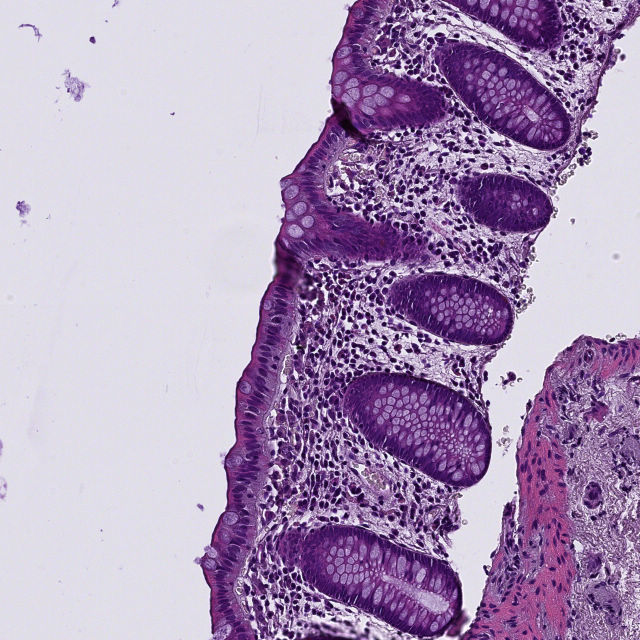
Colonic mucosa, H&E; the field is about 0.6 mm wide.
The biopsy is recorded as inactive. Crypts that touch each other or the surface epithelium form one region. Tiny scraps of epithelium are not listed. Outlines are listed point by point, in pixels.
Epithelium makes up about 40% of the tissue, in 7 regions, 3 cut by the border.
Epithelium:
390,0 358,0 349,9 332,57 333,112 318,140 281,183 284,216 275,241 275,275 260,302 251,359 235,391 235,443 224,461 227,504 200,561 210,590 214,639 256,639 237,583 258,533 258,501 270,468 267,414 280,389 305,265 315,258 408,263 421,258 427,245 418,234 391,223 369,223 337,209 326,195 326,177 336,160 359,149 373,131 429,126 446,113 446,103 433,87 370,64 372,42
436,50 435,60 451,86 491,129 545,152 569,140 571,120 561,102 518,62 467,41 449,40
443,0 536,51 557,47 563,37 555,0
459,182 457,196 462,206 492,230 525,234 549,222 553,211 550,199 519,177 485,173 465,176
349,386 344,409 378,449 457,489 471,487 485,476 493,451 492,432 480,410 461,392 397,372 369,373
391,288 394,309 443,339 488,347 506,340 512,332 513,308 490,283 461,275 429,273 409,277
282,538 283,559 312,586 397,630 435,639 455,634 466,620 461,581 426,553 353,525 293,530